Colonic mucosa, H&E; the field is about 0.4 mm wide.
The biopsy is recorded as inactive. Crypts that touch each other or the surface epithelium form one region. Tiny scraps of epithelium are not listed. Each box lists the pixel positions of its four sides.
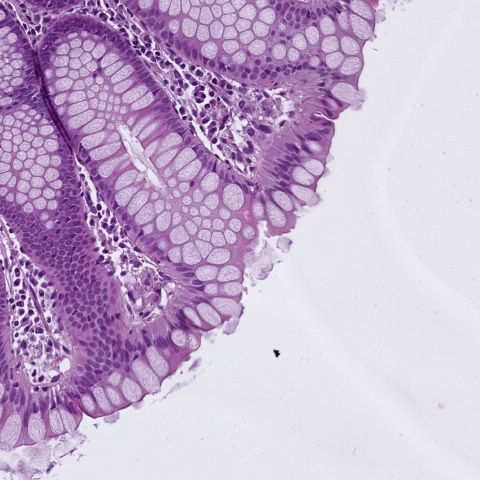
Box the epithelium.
left=0, top=0, right=380, bottom=446
left=23, top=0, right=83, bottom=12
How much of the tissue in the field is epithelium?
About 75%.